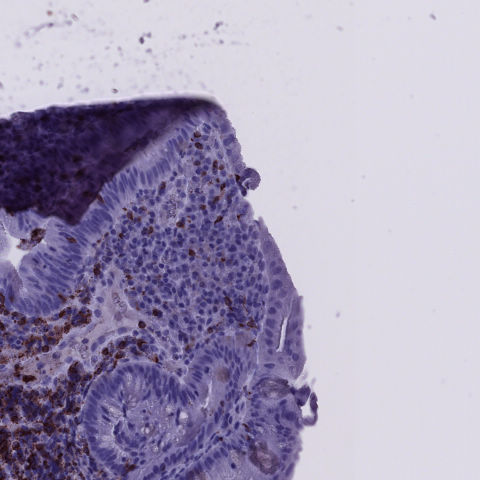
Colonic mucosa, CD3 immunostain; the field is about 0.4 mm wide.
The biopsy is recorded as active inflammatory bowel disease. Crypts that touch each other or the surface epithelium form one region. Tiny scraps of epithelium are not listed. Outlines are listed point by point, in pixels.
Epithelium:
(223, 107) (214, 103) (181, 115) (161, 139) (101, 188) (76, 224) (33, 211) (13, 214) (0, 210) (0, 304) (36, 316) (49, 316) (65, 306) (94, 242) (129, 206) (132, 194) (173, 176) (199, 128) (211, 125) (217, 131) (238, 185) (255, 190) (260, 175) (245, 164)
(263, 221) (258, 231) (268, 297) (257, 340) (245, 333) (215, 338) (182, 381) (153, 365) (125, 364) (88, 395) (81, 432) (119, 479) (156, 479) (187, 459) (229, 418) (249, 377) (247, 414) (235, 435) (176, 479) (292, 478) (311, 394) (307, 386) (292, 385) (305, 363) (303, 308)
Epithelium makes up about 40% of the tissue, in 2 regions, 2 cut by the border.